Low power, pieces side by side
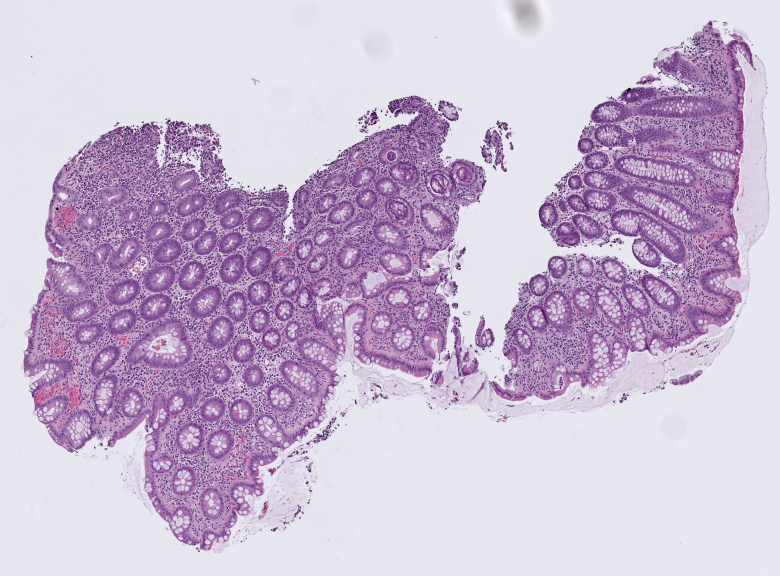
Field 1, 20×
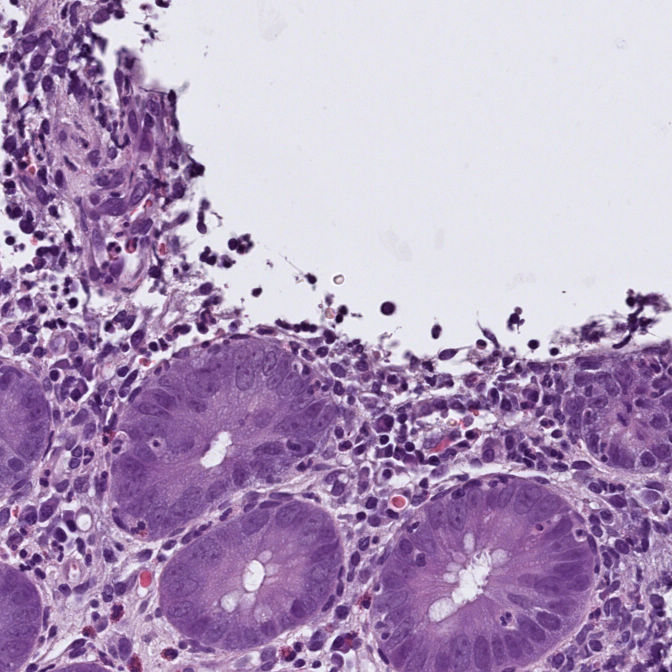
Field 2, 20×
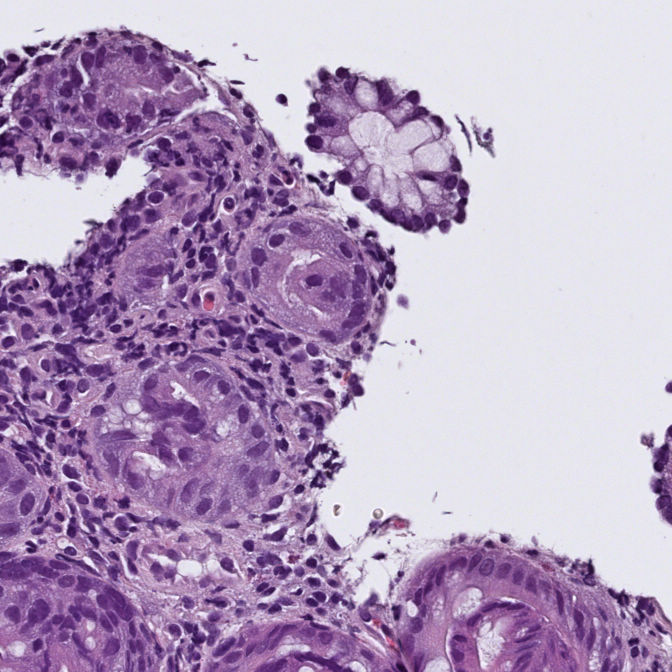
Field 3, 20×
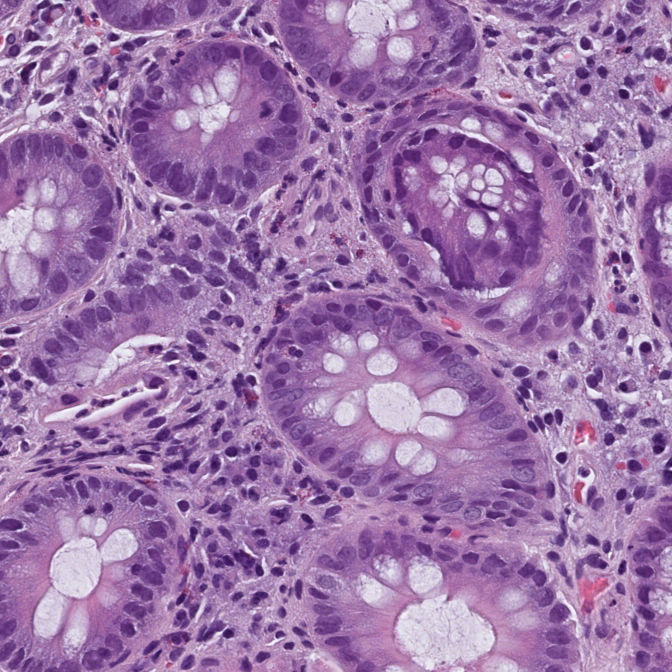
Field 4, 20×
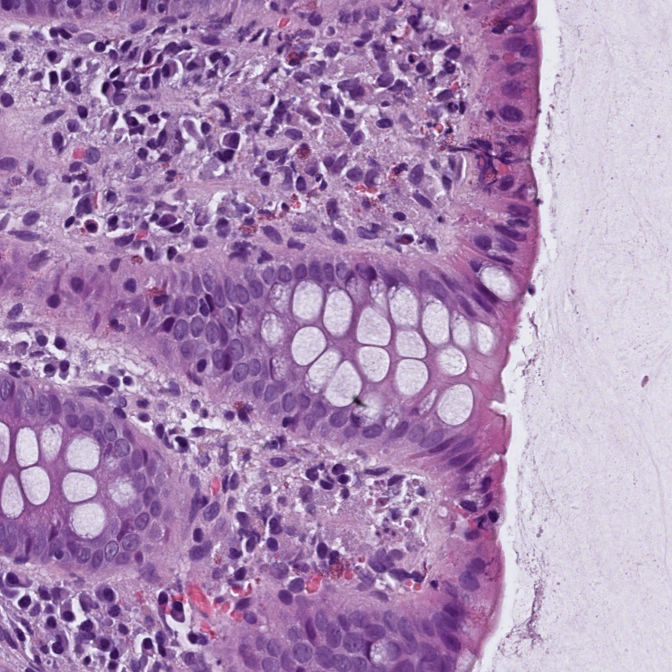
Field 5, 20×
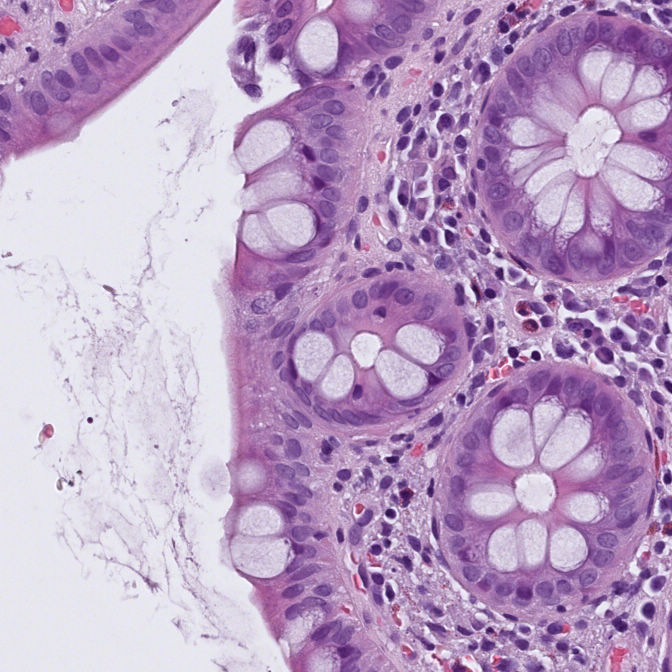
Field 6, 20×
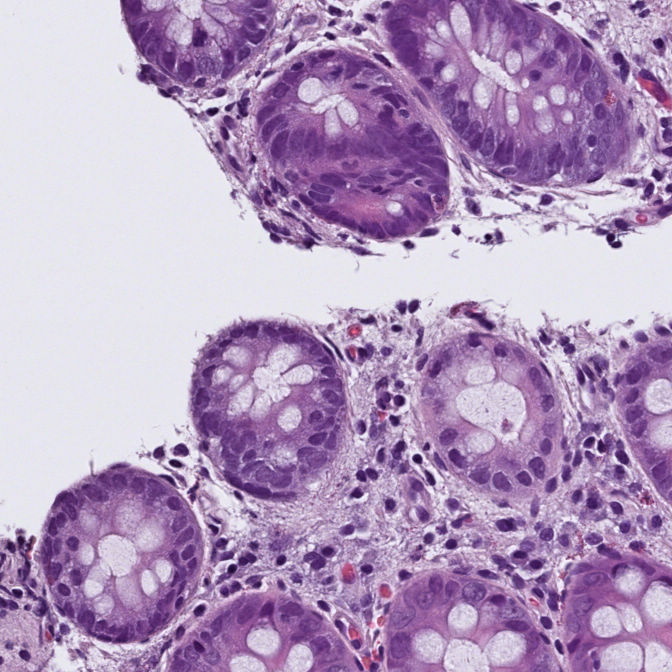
Endoscopic colon biopsy, H&E.
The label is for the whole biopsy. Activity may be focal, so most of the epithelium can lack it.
Inflammatory bowel disease, active.